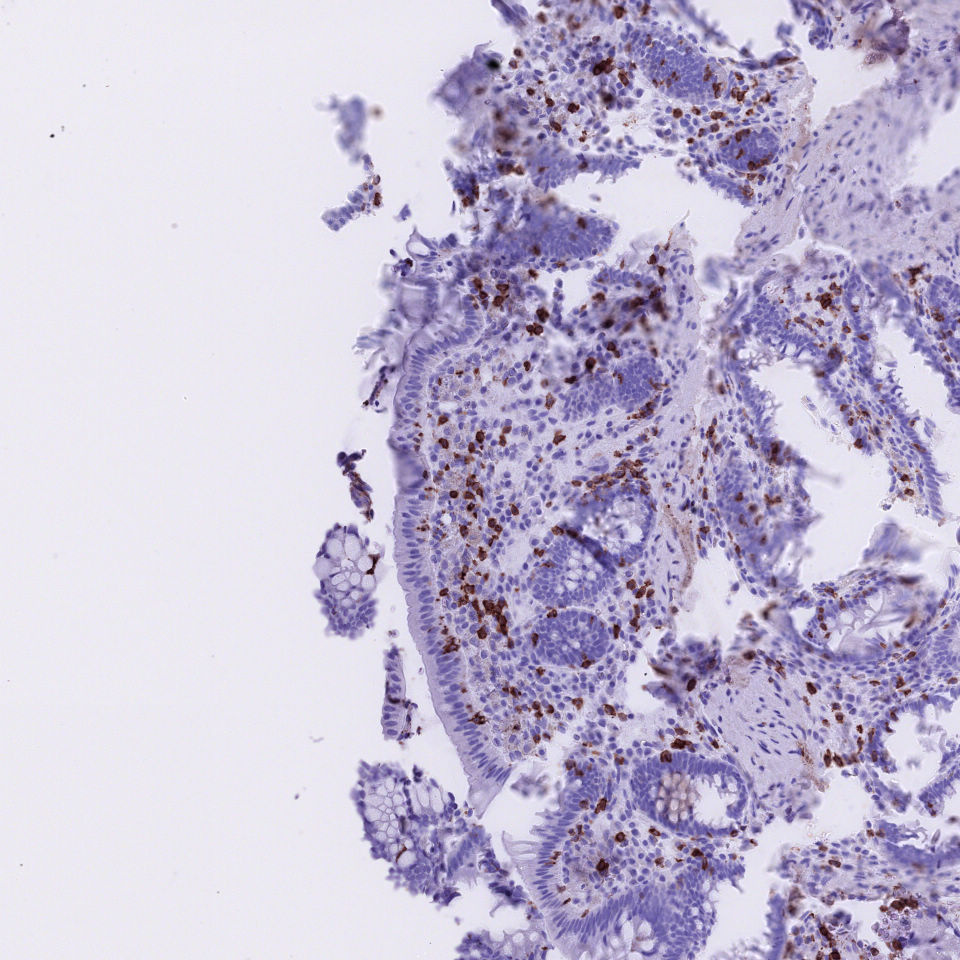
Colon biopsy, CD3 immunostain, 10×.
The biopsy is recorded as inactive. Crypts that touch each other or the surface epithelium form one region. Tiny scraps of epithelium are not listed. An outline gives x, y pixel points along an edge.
Epithelium makes up about 40% of the tissue, in 29 regions, 13 cut by the border.
Epithelium:
(357, 100) (339, 107) (340, 129) (337, 139) (341, 148) (350, 156) (350, 161) (355, 164) (362, 163) (368, 175) (365, 181) (348, 193) (348, 201) (344, 205) (329, 209) (324, 213) (322, 220) (334, 232) (338, 232) (349, 221) (355, 220) (362, 213) (368, 214) (373, 208) (379, 208) (382, 205) (381, 176) (373, 172) (372, 159) (360, 146) (364, 139) (366, 114) (363, 105)
(501, 54) (477, 49) (447, 79) (441, 100) (454, 112) (470, 106) (496, 77) (503, 61)
(451, 140) (463, 161) (446, 172) (461, 212) (471, 216) (461, 227) (470, 233) (470, 247) (512, 260) (573, 261) (610, 252) (617, 235) (614, 224) (573, 209) (555, 190) (583, 173) (598, 172) (597, 184) (607, 179) (614, 184) (629, 169) (639, 169) (639, 160) (541, 144) (501, 146) (491, 138) (491, 121) (482, 115)
(490, 0) (490, 4) (498, 11) (507, 26) (517, 30) (528, 25) (531, 16) (520, 2) (521, 0)
(620, 33) (625, 55) (668, 97) (702, 105) (720, 93) (724, 70) (671, 31) (627, 25)
(669, 0) (680, 13) (716, 39) (721, 41) (728, 39) (729, 37) (727, 34) (719, 31) (716, 22) (709, 22) (707, 20) (707, 14) (703, 10) (699, 12) (697, 10) (693, 0)
(781, 142) (767, 127) (744, 129) (731, 134) (721, 143) (717, 157) (723, 164) (736, 171) (753, 171) (772, 164) (781, 151)
(791, 0) (795, 7) (794, 15) (797, 20) (806, 18) (813, 20) (813, 28) (809, 35) (810, 44) (819, 50) (825, 50) (829, 46) (831, 36) (827, 18) (822, 10) (807, 0)
(415, 227) (404, 244) (407, 255) (396, 255) (382, 277) (381, 287) (390, 303) (378, 328) (363, 329) (356, 339) (366, 350) (383, 348) (389, 342) (394, 349) (384, 369) (385, 376) (394, 382) (386, 439) (396, 486) (391, 556) (407, 608) (407, 629) (425, 671) (433, 710) (455, 749) (468, 784) (471, 810) (479, 819) (514, 776) (516, 767) (492, 739) (469, 686) (466, 658) (441, 610) (428, 548) (429, 518) (436, 498) (422, 446) (430, 376) (445, 357) (478, 337) (484, 316) (478, 297) (454, 288) (441, 269) (442, 260) (464, 246) (458, 234) (452, 231) (438, 239) (426, 237)
(701, 168) (699, 176) (711, 189) (721, 191) (725, 199) (736, 201) (744, 207) (752, 205) (754, 194) (747, 187) (707, 167)
(664, 372) (657, 361) (649, 356) (639, 355) (621, 363) (610, 373) (593, 373) (580, 386) (561, 396) (559, 415) (565, 422) (577, 424) (612, 408) (635, 410) (661, 389)
(654, 270) (642, 263) (630, 268) (611, 268) (608, 266) (596, 274) (596, 278) (601, 283) (647, 289) (652, 282)
(768, 270) (754, 284) (750, 298) (731, 295) (714, 309) (707, 333) (722, 340) (720, 351) (753, 417) (755, 445) (763, 461) (791, 472) (789, 514) (773, 523) (766, 521) (754, 500) (746, 465) (736, 458) (727, 460) (721, 470) (717, 503) (749, 568) (782, 597) (768, 609) (780, 622) (785, 641) (802, 653) (838, 666) (872, 666) (914, 643) (934, 623) (959, 585) (959, 565) (947, 556) (942, 568) (946, 578) (943, 589) (927, 584) (921, 574) (882, 575) (874, 584) (839, 600) (818, 599) (803, 588) (799, 566) (809, 557) (803, 537) (814, 520) (811, 495) (804, 484) (815, 471) (779, 438) (775, 430) (779, 405) (771, 392) (752, 382) (749, 373) (785, 359) (797, 368) (808, 366) (820, 399) (827, 400) (831, 416) (838, 418) (833, 423) (825, 419) (822, 424) (835, 434) (838, 427) (846, 429) (853, 447) (867, 457) (874, 454) (874, 448) (836, 378) (838, 355) (791, 322) (789, 311) (796, 301) (792, 272)
(866, 260) (853, 268) (844, 283) (841, 297) (853, 330) (857, 370) (872, 396) (897, 422) (899, 430) (920, 459) (928, 516) (938, 527) (948, 521) (959, 523) (955, 533) (955, 549) (959, 552) (959, 516) (954, 517) (943, 507) (940, 492) (942, 484) (951, 482) (950, 476) (937, 468) (931, 447) (940, 437) (937, 425) (930, 417) (922, 416) (919, 410) (907, 411) (909, 405) (903, 396) (903, 386) (894, 373) (898, 362) (889, 349) (877, 343) (877, 329) (887, 328) (892, 319) (893, 327) (900, 329) (907, 340) (913, 341) (910, 353) (918, 352) (924, 358) (925, 366) (943, 376) (942, 382) (947, 389) (945, 404) (956, 415) (959, 415) (959, 379) (916, 318) (914, 306) (897, 274) (882, 261)
(939, 276) (930, 284) (927, 300) (940, 333) (959, 362) (959, 285)
(651, 495) (624, 485) (580, 499) (572, 518) (551, 531) (551, 548) (527, 581) (532, 596) (549, 607) (595, 604) (646, 550) (656, 523)
(336, 525) (325, 535) (317, 556) (318, 599) (329, 628) (354, 638) (378, 614) (374, 593) (385, 577) (385, 549) (377, 545) (370, 550) (371, 542) (354, 526)
(528, 637) (529, 648) (536, 656) (555, 667) (586, 669) (595, 666) (609, 645) (604, 623) (594, 614) (583, 611) (551, 615)
(864, 552) (866, 561) (882, 561) (900, 565) (905, 562) (919, 562) (924, 550) (921, 546) (914, 545) (910, 541) (908, 532) (896, 522) (890, 520) (874, 533) (869, 540) (868, 548)
(959, 599) (929, 647) (929, 661) (936, 671) (959, 671)
(357, 770) (352, 797) (369, 852) (390, 865) (409, 893) (431, 895) (433, 903) (449, 907) (462, 896) (458, 883) (472, 887) (481, 880) (495, 910) (524, 912) (525, 928) (499, 937) (488, 930) (467, 934) (455, 959) (548, 959) (553, 949) (567, 959) (692, 959) (718, 922) (712, 893) (722, 883) (740, 890) (746, 872) (738, 860) (704, 860) (665, 883) (637, 886) (597, 908) (582, 908) (563, 881) (561, 849) (580, 817) (613, 786) (598, 764) (569, 760) (562, 767) (564, 781) (555, 784) (555, 796) (529, 831) (535, 839) (501, 840) (508, 861) (499, 860) (482, 826) (448, 851) (459, 805) (436, 779) (409, 777) (391, 762) (364, 763)
(393, 647) (384, 661) (386, 682) (381, 725) (386, 739) (403, 743) (410, 734) (410, 722) (406, 715) (409, 708) (402, 650)
(548, 775) (543, 774) (537, 777) (536, 776) (537, 771) (535, 767) (532, 772) (528, 775) (522, 773) (520, 777) (510, 785) (510, 789) (517, 792) (524, 798) (528, 798) (533, 793) (538, 797) (542, 798) (548, 793) (549, 786) (545, 782) (545, 780) (548, 778)
(635, 768) (631, 791) (636, 804) (653, 821) (680, 835) (724, 837) (737, 827) (748, 802) (744, 779) (721, 761) (676, 751); excluding (705, 785) (715, 787) (720, 797) (734, 797) (735, 800) (732, 803) (725, 804) (725, 814) (729, 819) (726, 824) (720, 818) (716, 824) (699, 820) (700, 813) (697, 810) (697, 804) (702, 799) (701, 789)
(959, 685) (942, 693) (929, 693) (901, 702) (889, 708) (869, 730) (865, 744) (865, 768) (880, 797) (899, 811) (905, 810) (912, 803) (912, 795) (904, 792) (893, 783) (885, 783) (879, 777) (877, 771) (879, 769) (885, 774) (894, 774) (900, 770) (896, 760) (891, 756) (885, 745) (887, 739) (895, 733) (892, 725) (898, 723) (901, 716) (907, 713) (917, 718) (914, 727) (916, 733) (928, 736) (927, 738) (921, 737) (919, 742) (927, 752) (936, 752) (937, 750) (940, 752) (939, 765) (959, 757) (959, 734) (948, 737) (947, 732) (940, 724) (928, 723) (926, 721) (926, 709) (928, 706) (932, 706) (936, 719) (942, 712) (950, 713) (954, 703) (959, 698)
(959, 767) (941, 774) (919, 792) (915, 803) (919, 815) (937, 818) (944, 813) (945, 800) (956, 794)
(781, 896) (775, 894) (767, 902) (769, 910) (764, 918) (768, 930) (762, 933) (764, 942) (769, 946) (767, 950) (760, 947) (761, 941) (756, 938) (748, 945) (735, 945) (729, 952) (721, 952) (713, 959) (782, 959) (788, 940) (788, 908)
(870, 814) (869, 820) (875, 830) (874, 843) (891, 865) (920, 875) (959, 866) (959, 834) (942, 837) (941, 833) (935, 832) (930, 835) (918, 819) (912, 823) (897, 824) (883, 819) (875, 811)
(903, 921) (899, 941) (915, 950) (910, 959) (959, 959) (959, 930) (936, 911) (924, 909)